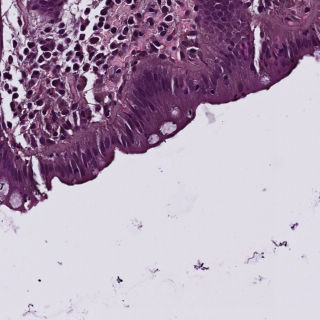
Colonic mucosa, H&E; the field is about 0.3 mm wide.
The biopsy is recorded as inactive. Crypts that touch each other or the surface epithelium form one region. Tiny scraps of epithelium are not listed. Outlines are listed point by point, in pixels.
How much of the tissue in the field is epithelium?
About 50%.
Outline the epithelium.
(0, 207) (25, 211) (36, 204) (41, 187) (50, 187) (54, 179) (69, 186) (83, 184) (111, 165) (117, 153) (141, 155) (187, 126) (199, 106) (217, 106) (269, 89) (304, 58) (319, 56) (319, 0) (313, 0) (308, 16) (291, 25) (256, 21) (243, 0) (193, 0) (199, 27) (195, 57) (183, 63) (158, 58) (142, 63) (110, 114) (35, 161) (15, 153) (3, 131) (0, 0)
(28, 0) (31, 11) (43, 21) (56, 25) (63, 22) (69, 0)